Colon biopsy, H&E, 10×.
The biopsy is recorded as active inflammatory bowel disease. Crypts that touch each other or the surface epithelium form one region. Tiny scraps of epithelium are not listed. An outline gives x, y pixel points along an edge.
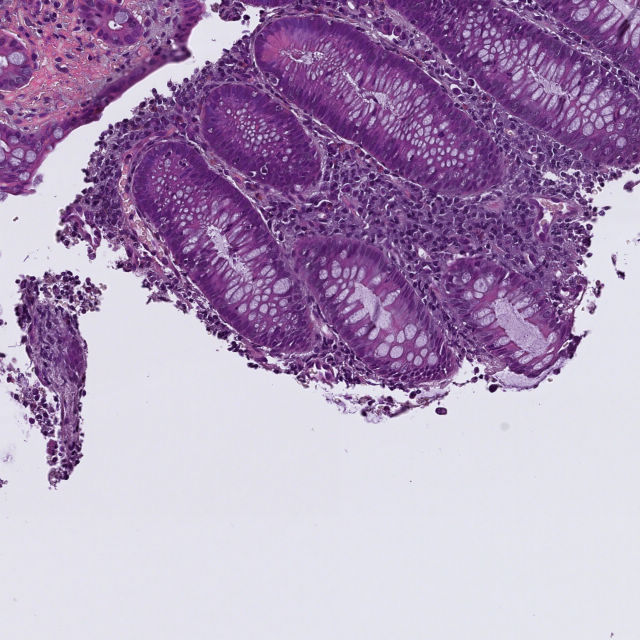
Epithelium:
0,31 0,91 12,92 30,80 36,68 36,58 20,41
204,0 175,0 180,13 166,40 119,78 35,129 0,122 0,196 23,194 47,156 73,131 99,120 112,102 161,67 187,60 189,37 205,15
79,2 78,14 85,29 108,46 124,48 135,44 141,37 142,26 127,7 111,0
210,94 202,134 216,155 287,196 302,196 318,185 321,154 292,113 246,85 226,84
254,39 276,91 393,172 461,196 501,182 491,138 417,66 347,23 290,16
385,0 517,117 598,166 639,163 639,102 587,56 493,0
535,0 639,78 639,0
144,156 134,176 134,205 242,335 280,354 310,351 318,335 302,277 329,323 376,373 411,385 455,374 460,362 443,331 380,250 364,241 309,238 289,260 252,204 197,151 166,142
448,269 448,305 502,366 536,379 558,373 573,356 579,338 541,285 484,258 461,259; excluding 499,303 513,308 528,324 537,330 539,339 544,346 540,352 533,348 522,346 511,337 506,327 501,323 498,314
Epithelium makes up about 50% of the tissue, in 9 regions, 5 cut by the border.